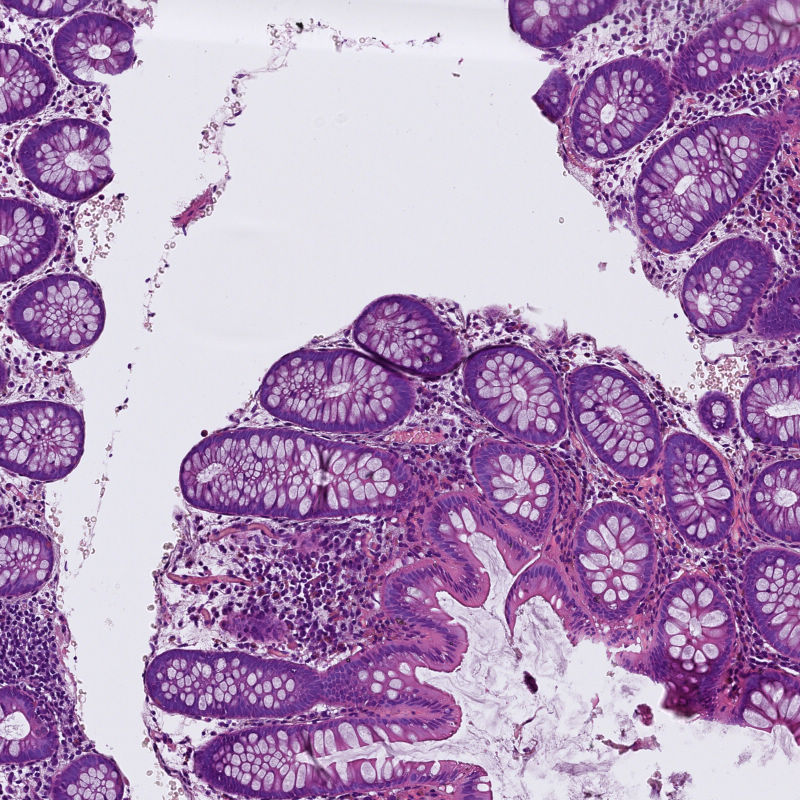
Colon biopsy, H&E, 10×.
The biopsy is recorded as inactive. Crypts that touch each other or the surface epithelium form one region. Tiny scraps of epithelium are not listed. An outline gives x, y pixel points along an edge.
Epithelium makes up about 55% of the tissue, in 27 regions, 16 cut by the border.
Epithelium:
0,42 0,125 39,113 49,103 57,85 43,60 24,46
0,0 23,15 38,20 56,20 70,16 94,0
57,119 24,140 18,163 40,190 64,202 82,203 113,178 107,153 110,134 88,119
130,24 93,12 71,20 53,41 56,65 70,81 82,86 93,82 94,71 111,76 121,74 136,58 135,34
508,15 522,39 548,50 567,44 610,14 621,0 509,0
561,71 555,71 534,97 543,115 550,120 562,118 571,100 571,81
660,63 640,56 623,57 599,67 587,79 573,108 570,129 573,141 588,156 603,161 625,154 664,122 674,102 675,87
799,94 767,115 715,116 667,141 644,165 634,191 635,221 647,240 680,253 735,208 763,176 783,135 799,129
799,0 753,0 717,21 680,50 671,70 674,80 690,91 709,93 745,70 771,73 799,60
49,211 25,200 0,198 0,236 8,240 0,245 0,284 34,272 50,257 60,229
761,242 730,238 690,268 680,287 680,304 694,328 709,337 744,328 774,271 772,253
10,304 9,321 17,334 29,344 54,353 73,353 92,346 105,327 103,295 96,284 81,275 49,275 32,283
462,350 429,305 413,296 387,295 354,322 356,349 302,348 286,354 265,375 258,398 273,416 305,428 376,434 411,412 416,399 412,377 430,380 452,372
467,359 464,390 474,409 521,441 551,445 564,435 569,404 586,444 618,475 643,477 661,462 666,509 688,543 704,549 726,538 736,518 737,494 723,458 693,434 665,439 653,404 634,379 618,369 587,364 570,375 566,401 554,371 518,343 487,345
799,365 763,368 741,394 741,425 754,441 768,447 799,449 799,413 777,417 768,412 770,407 799,403
799,275 782,285 759,314 756,331 763,339 784,341 799,334
1,405 2,468 46,483 60,480 76,468 85,451 86,424 81,413 68,404 48,400
652,527 625,503 594,506 574,536 573,589 560,567 538,549 549,536 558,505 558,484 549,463 534,450 488,439 471,455 480,491 447,493 427,515 425,532 435,556 401,567 380,591 383,611 414,634 414,640 374,646 326,670 235,650 171,649 147,669 145,686 159,708 194,719 284,718 316,706 373,711 221,734 195,755 194,769 204,781 233,795 310,799 433,787 449,789 449,799 494,799 479,765 406,760 394,748 439,742 460,726 462,711 453,697 421,681 416,669 447,673 464,659 467,634 439,595 470,609 487,599 491,580 471,538 491,541 513,578 504,603 509,626 524,606 540,599 576,644 606,639 599,625 621,624 646,595 657,561
179,470 181,492 191,506 230,517 299,522 393,517 417,495 410,470 395,454 281,427 218,431 197,444
714,392 707,394 700,401 697,413 707,431 719,436 727,433 735,423 736,411 729,396
787,459 769,466 756,477 748,497 748,510 766,534 785,542 799,543 799,459
48,537 22,525 0,529 0,598 33,594 51,579 56,554
286,634 268,602 253,603 227,616 220,624 227,634 258,642 276,641
679,578 664,595 654,633 640,638 638,652 618,652 617,664 660,683 664,705 679,715 744,728 758,717 767,732 785,727 799,745 799,679 782,670 759,671 743,686 738,702 729,704 725,677 737,644 732,611 706,575
765,548 743,569 742,594 765,640 799,661 799,554
0,689 0,766 35,763 52,755 60,739 49,712 16,687; excluding 19,712 24,716 29,725 28,733 22,738 8,739 2,736 0,725 12,718 16,712
126,781 112,758 88,754 72,762 56,778 51,788 52,799 123,799